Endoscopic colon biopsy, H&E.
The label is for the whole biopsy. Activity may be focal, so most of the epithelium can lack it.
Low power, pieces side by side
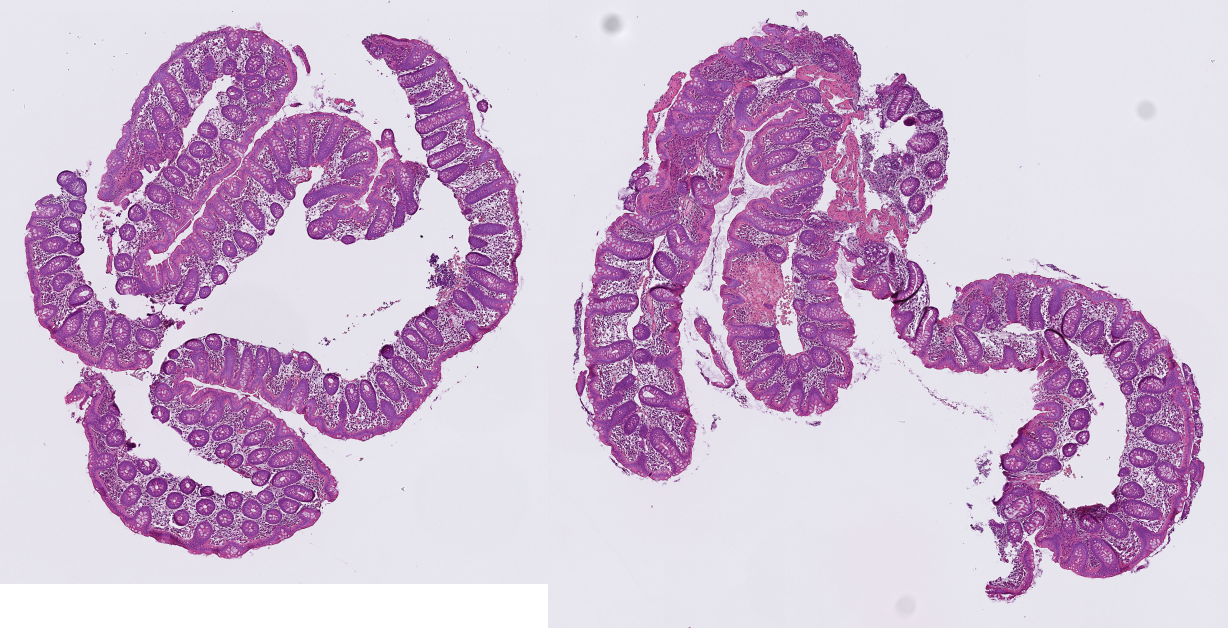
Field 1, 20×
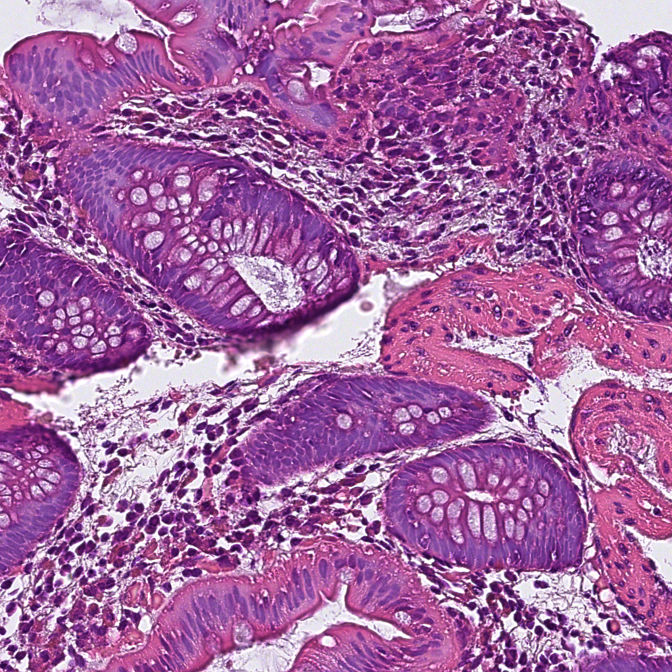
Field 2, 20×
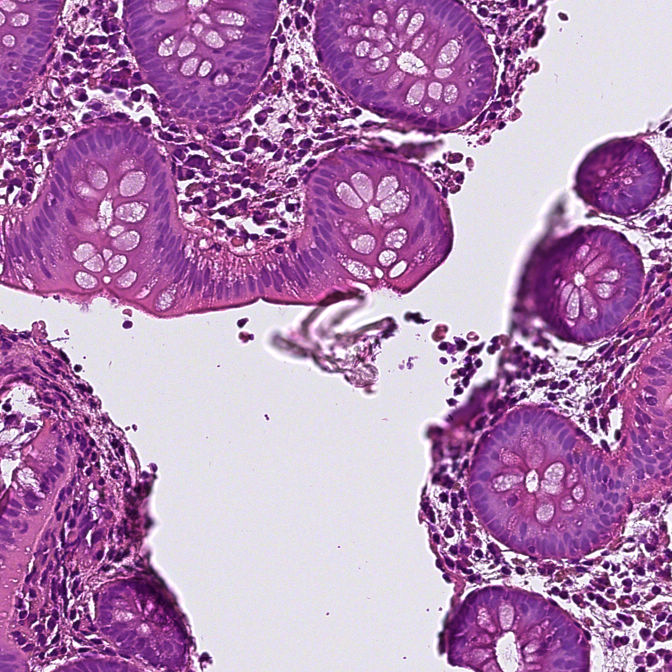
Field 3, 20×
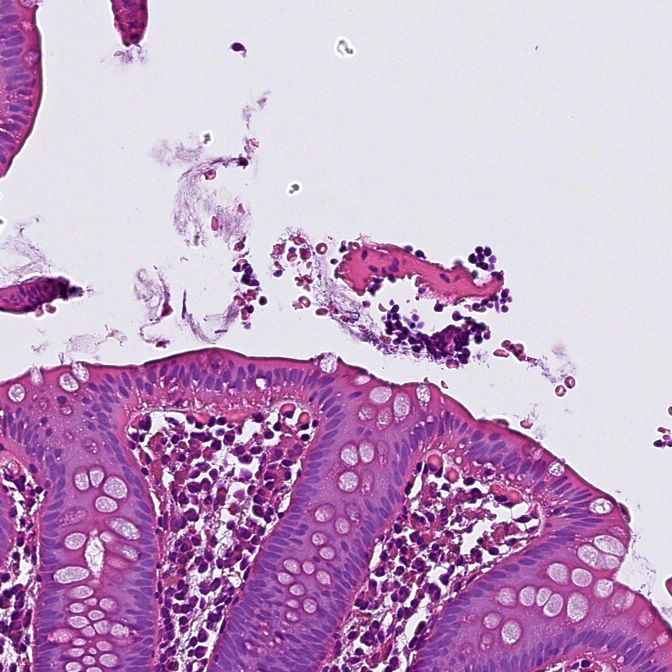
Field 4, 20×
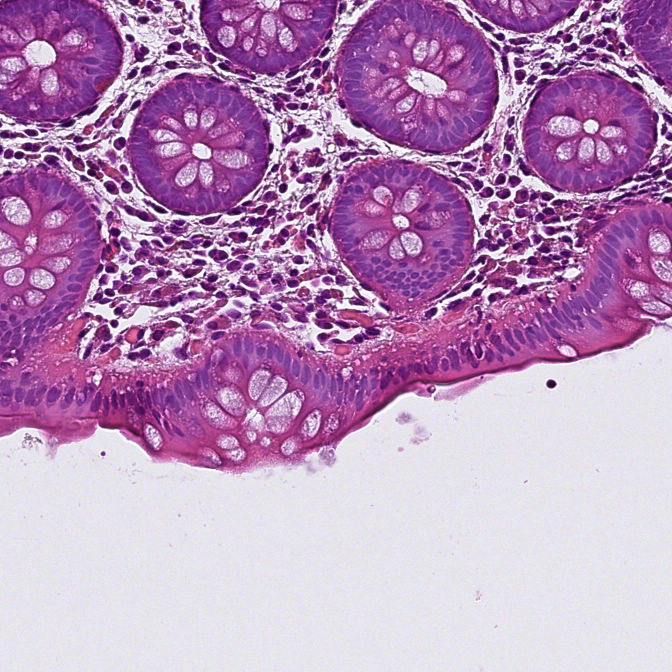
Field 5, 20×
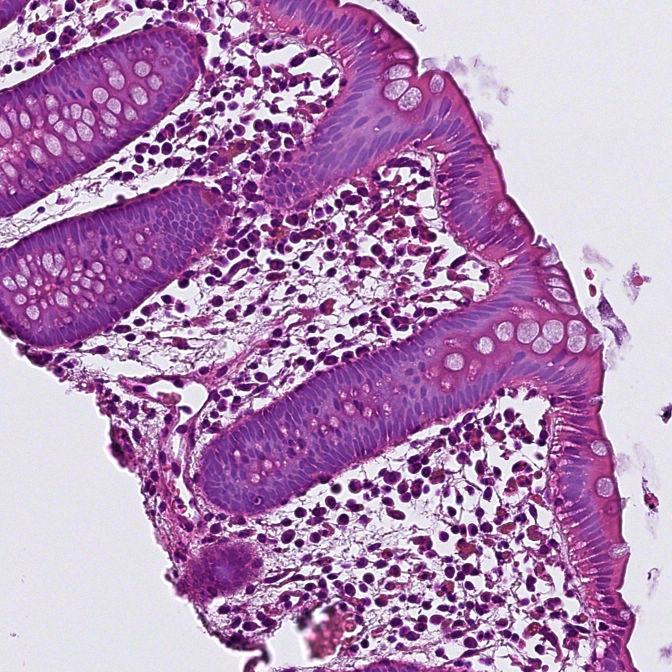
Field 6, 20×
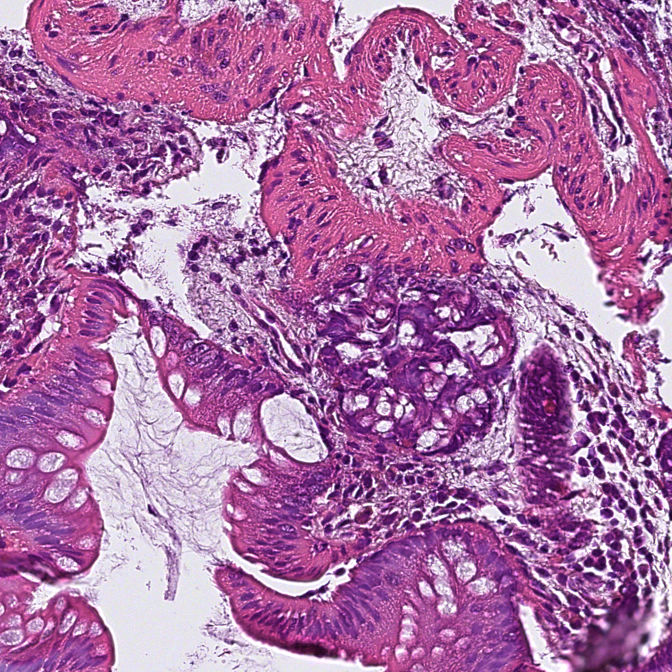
No active colitis: no neutrophils within the epithelium.